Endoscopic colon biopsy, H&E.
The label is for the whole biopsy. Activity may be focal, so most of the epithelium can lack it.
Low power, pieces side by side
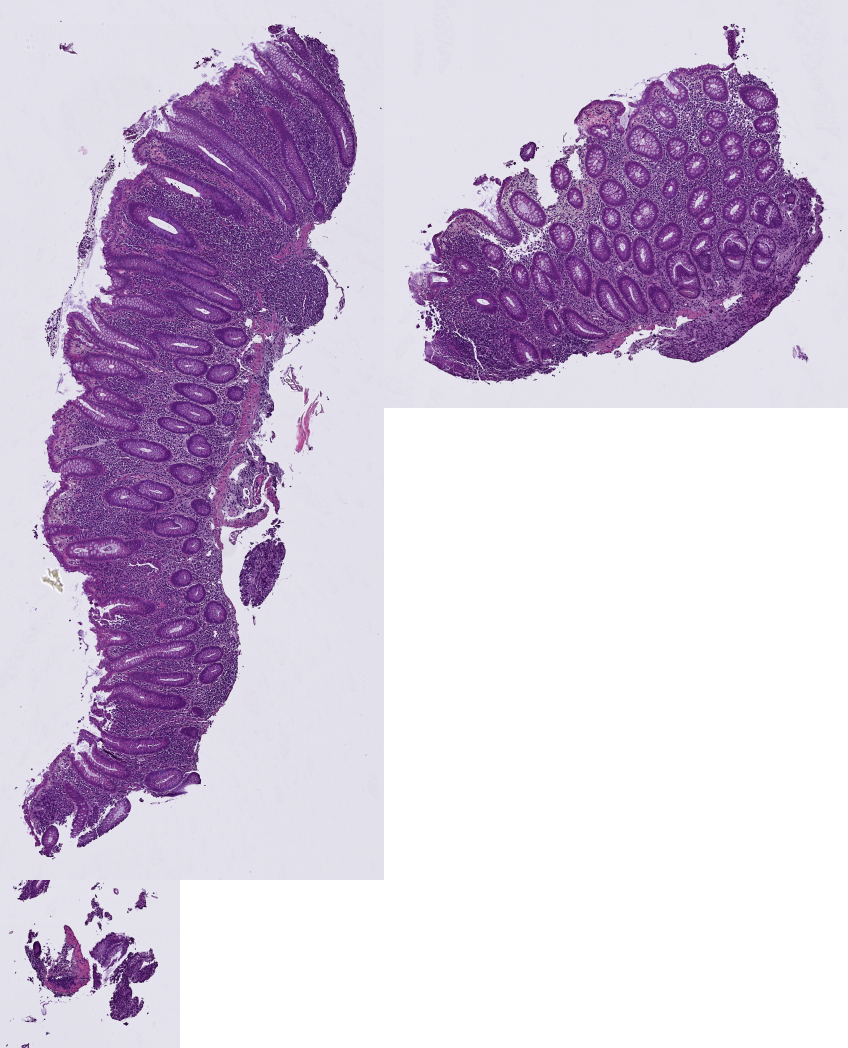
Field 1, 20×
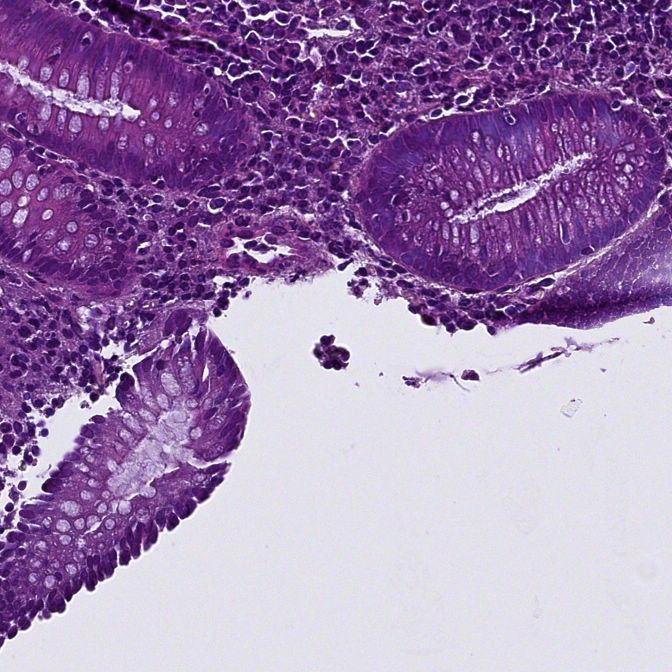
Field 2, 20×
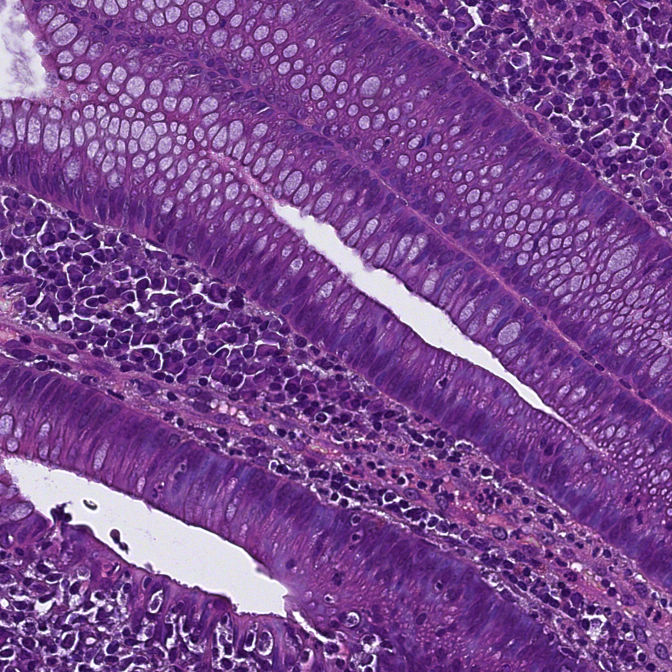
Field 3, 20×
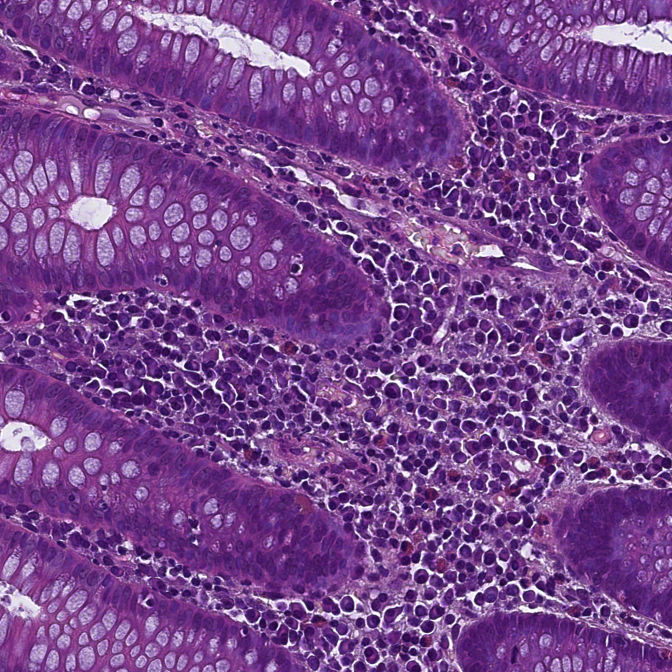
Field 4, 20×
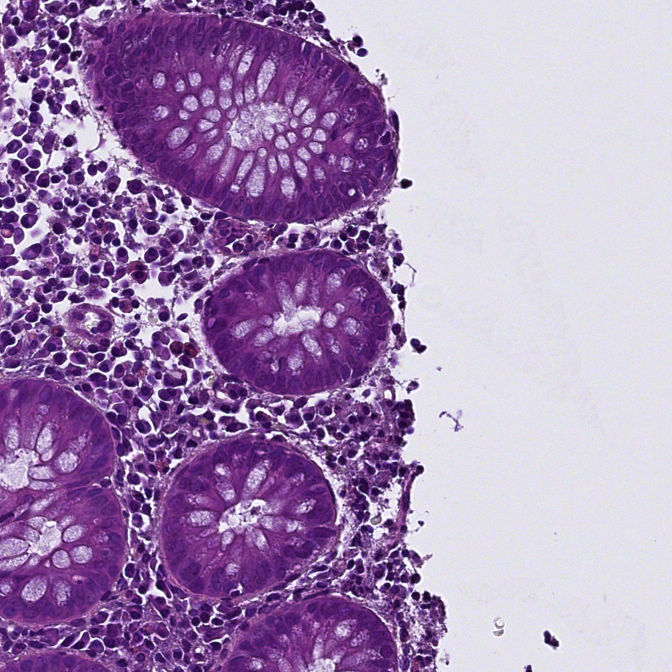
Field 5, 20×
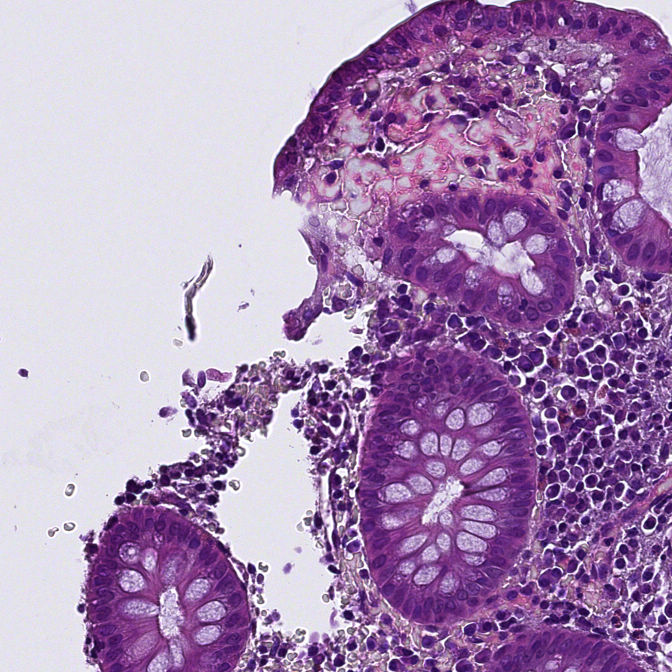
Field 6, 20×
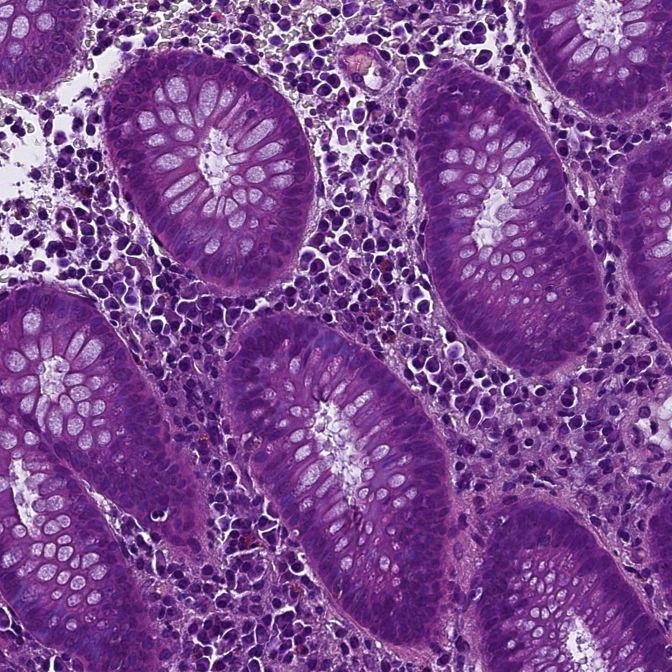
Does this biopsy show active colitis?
Colonic mucosa with active inflammation (intraepithelial neutrophils), in inflammatory bowel disease.